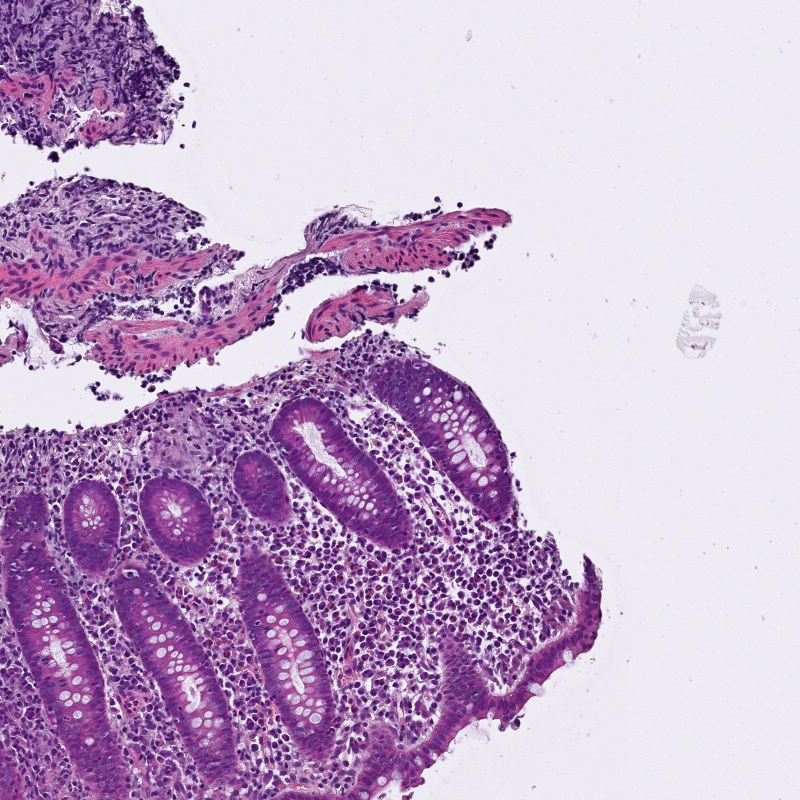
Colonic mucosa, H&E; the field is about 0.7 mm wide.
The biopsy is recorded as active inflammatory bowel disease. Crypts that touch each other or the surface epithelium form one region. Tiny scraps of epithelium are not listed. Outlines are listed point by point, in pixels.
Epithelium:
381,364 369,376 372,393 404,419 472,504 492,520 502,519 514,499 509,452 477,396 421,359
23,494 7,511 0,540 5,596 24,658 95,799 130,799 131,778 108,717 103,675 47,550 45,498
86,480 76,485 65,501 64,532 76,563 98,577 110,566 117,547 121,514 116,499 103,482
151,480 141,494 140,508 154,542 179,564 198,562 208,554 216,534 206,500 195,487 175,477
244,454 234,471 234,484 240,497 258,518 276,524 286,521 291,505 281,471 261,452
285,403 270,435 294,474 354,532 388,548 406,544 413,524 401,497 336,414 312,397; excluding 297,427 300,427 304,424 312,424 320,435 320,441 322,443 323,449 342,468 345,473 343,476 339,476 334,468 323,462 320,462 316,458 315,454 306,442 304,436 296,430
120,573 114,581 119,619 159,685 184,746 208,783 235,785 238,741 209,657 150,573 138,567
254,549 239,570 239,608 258,655 265,688 303,754 320,762 330,754 336,733 336,706 325,655 280,571 266,554
592,561 583,556 583,584 578,594 576,618 569,631 531,659 514,690 493,693 466,646 450,639 442,650 441,714 431,734 421,744 403,750 391,733 379,726 367,739 368,755 356,785 349,792 286,792 274,799 374,799 391,783 407,791 424,782 423,771 436,763 461,730 489,718 507,724 532,697 539,695 537,687 557,668 589,651 595,643 603,615 603,581
0,740 0,799 26,799 14,760 4,750
Epithelium makes up about 30% of the tissue, in 10 regions, 3 cut by the border.